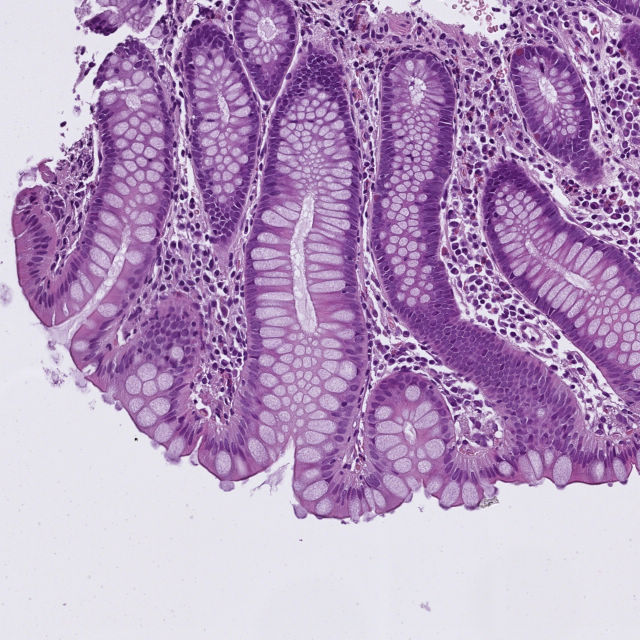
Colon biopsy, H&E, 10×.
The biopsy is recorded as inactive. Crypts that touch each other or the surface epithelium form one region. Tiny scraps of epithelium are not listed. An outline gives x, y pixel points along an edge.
Epithelium:
16,197 16,273 33,313 50,328 82,317 68,345 73,363 170,459 195,460 232,483 269,472 292,447 292,489 300,506 320,519 391,512 420,490 444,509 474,510 497,482 554,482 563,464 567,484 622,483 634,469 639,475 639,428 620,441 596,435 557,374 461,314 440,257 441,197 453,170 457,97 443,63 429,52 392,57 380,79 369,243 395,313 489,401 499,436 479,453 457,449 451,414 436,387 399,371 368,400 366,470 343,471 367,363 358,282 362,159 343,63 324,44 312,43 270,122 260,197 244,246 249,347 235,414 225,426 194,404 202,333 186,298 164,300 134,337 117,340 119,322 153,269 176,178 175,112 143,42 120,43 97,71 94,119 103,165 80,240 56,277 56,229 40,191 29,187; excluding 294,243 302,244 303,275 305,278 306,289 313,305 315,314 315,327 312,330 306,329 299,318 297,305 296,265 293,259
89,26 102,35 113,34 123,25 136,32 142,32 152,23 157,2 156,0 95,0 101,10 89,21
287,0 240,0 233,18 240,56 215,25 199,27 183,46 191,163 209,240 219,253 236,237 257,161 261,111 253,87 272,100 299,41
522,47 511,58 508,77 531,134 577,180 598,184 604,166 592,145 593,111 579,71 552,47
600,0 615,11 639,20 639,0
628,26 622,30 622,44 639,71 639,26
495,165 481,209 500,270 639,419 639,270 620,249 569,223 520,165
Epithelium makes up about 65% of the tissue, in 7 regions, 6 cut by the border.